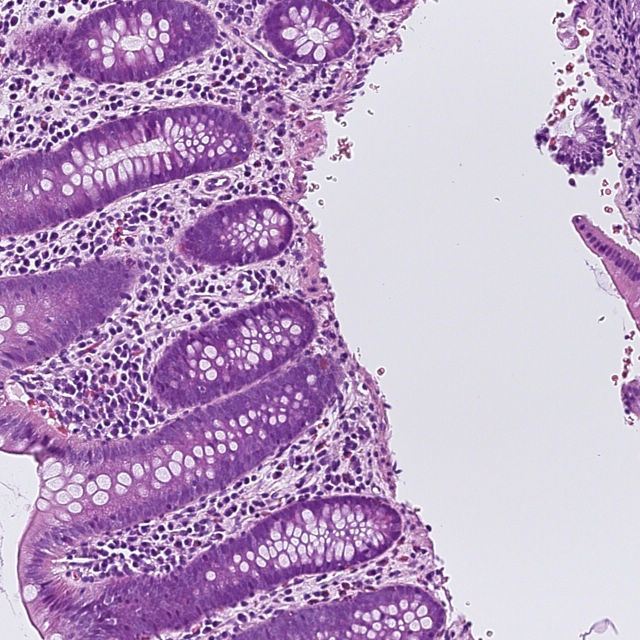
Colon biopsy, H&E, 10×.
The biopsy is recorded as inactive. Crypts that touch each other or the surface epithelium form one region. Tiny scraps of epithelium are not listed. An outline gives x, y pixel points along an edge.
Epithelium:
(252, 129) (221, 106) (160, 108) (102, 124) (56, 150) (0, 163) (0, 238) (82, 218) (135, 191) (231, 169) (251, 155)
(218, 27) (208, 12) (189, 2) (127, 1) (92, 13) (73, 28) (41, 26) (21, 45) (46, 67) (66, 66) (102, 84) (141, 83) (205, 53)
(264, 20) (268, 41) (301, 65) (325, 65) (342, 58) (356, 37) (350, 22) (322, 0) (284, 0)
(365, 0) (375, 11) (381, 14) (398, 11) (410, 2) (410, 0)
(592, 101) (582, 104) (580, 113) (572, 123) (573, 133) (563, 136) (558, 141) (558, 149) (554, 156) (558, 164) (565, 165) (576, 172) (582, 173) (597, 168) (607, 141) (604, 120)
(295, 225) (272, 199) (240, 199) (190, 226) (179, 238) (179, 249) (186, 259) (200, 264) (241, 267) (279, 255) (290, 244)
(577, 216) (573, 221) (588, 248) (600, 258) (639, 330) (639, 256) (616, 242) (587, 217)
(0, 279) (0, 449) (37, 463) (39, 494) (18, 546) (21, 601) (43, 639) (150, 639) (182, 631) (295, 577) (367, 562) (400, 536) (401, 517) (378, 496) (301, 500) (183, 570) (93, 587) (71, 584) (59, 572) (69, 548) (231, 485) (316, 422) (344, 373) (332, 359) (314, 356) (240, 392) (297, 357) (318, 329) (313, 312) (300, 303) (264, 301) (183, 332) (154, 369) (152, 388) (172, 407) (237, 395) (149, 436) (84, 442) (12, 400) (7, 380) (102, 324) (132, 291) (136, 261) (111, 256)
(639, 377) (625, 385) (621, 390) (621, 400) (625, 413) (628, 415) (633, 414) (639, 418)
(447, 613) (421, 587) (391, 584) (282, 612) (231, 639) (436, 639)
Epithelium makes up about 50% of the tissue, in 10 regions, 8 cut by the border.